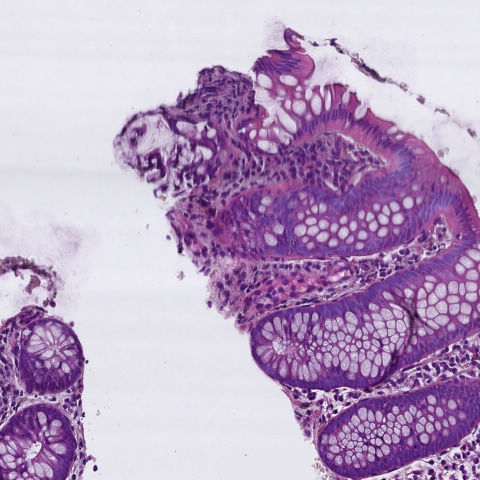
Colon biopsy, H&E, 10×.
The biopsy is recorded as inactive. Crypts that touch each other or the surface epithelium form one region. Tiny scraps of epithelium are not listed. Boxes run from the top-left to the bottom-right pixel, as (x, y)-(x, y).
Epithelium:
(166, 115)-(230, 187)
(211, 28)-(479, 391)
(12, 316)-(86, 395)
(316, 377)-(479, 479)
(0, 403)-(77, 479)
Epithelium makes up about 60% of the tissue, in 5 regions, 3 cut by the border.